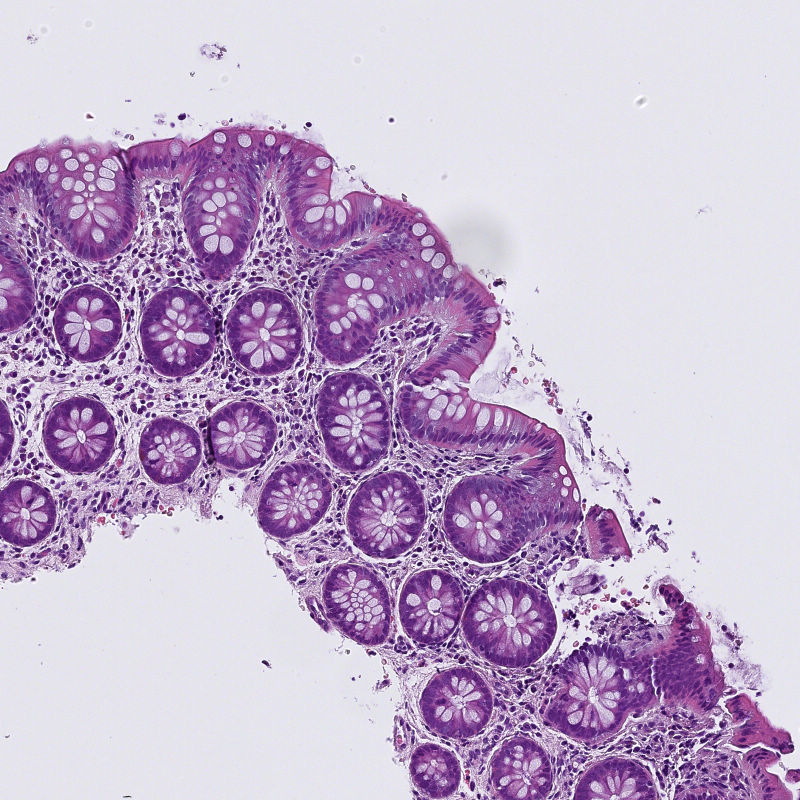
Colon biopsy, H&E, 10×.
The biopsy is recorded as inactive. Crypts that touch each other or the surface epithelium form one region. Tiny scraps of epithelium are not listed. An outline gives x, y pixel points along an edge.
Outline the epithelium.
(0, 172) (0, 333) (19, 328) (35, 305) (32, 278) (11, 233) (11, 221) (20, 210) (35, 211) (70, 253) (97, 263) (131, 240) (144, 185) (178, 178) (184, 187) (182, 217) (201, 270) (218, 281) (230, 275) (247, 252) (265, 188) (275, 182) (290, 229) (301, 243) (322, 250) (356, 237) (371, 238) (326, 274) (315, 296) (320, 352) (330, 362) (348, 364) (367, 352) (385, 326) (416, 314) (449, 318) (450, 332) (401, 389) (398, 406) (406, 429) (426, 445) (496, 450) (523, 461) (509, 476) (472, 476) (452, 491) (445, 503) (444, 528) (454, 548) (473, 561) (494, 564) (551, 530) (581, 529) (600, 562) (630, 552) (613, 510) (586, 506) (564, 440) (555, 430) (510, 407) (474, 399) (461, 385) (496, 344) (502, 316) (494, 296) (455, 261) (448, 242) (422, 211) (363, 191) (335, 199) (334, 163) (321, 147) (282, 131) (234, 126) (199, 140) (174, 137) (128, 148) (62, 140) (23, 152)
(84, 286) (62, 300) (54, 316) (54, 329) (68, 355) (93, 363) (113, 351) (122, 336) (123, 323) (118, 305) (108, 294)
(168, 288) (146, 310) (140, 326) (145, 355) (158, 371) (181, 377) (199, 369) (210, 358) (218, 325) (198, 295) (188, 289)
(259, 288) (241, 298) (229, 315) (228, 341) (235, 358) (247, 369) (269, 376) (292, 366) (305, 335) (292, 302) (278, 290)
(342, 373) (330, 377) (319, 392) (317, 421) (331, 460) (343, 470) (359, 473) (387, 453) (391, 416) (372, 380)
(19, 479) (0, 492) (0, 535) (9, 543) (27, 548) (51, 534) (57, 519) (57, 504) (43, 486)
(0, 398) (0, 468) (6, 462) (16, 438) (10, 414)
(73, 397) (51, 413) (44, 430) (44, 445) (50, 458) (75, 475) (89, 474) (112, 456) (117, 429) (101, 403)
(163, 417) (153, 421) (142, 435) (139, 457) (147, 474) (156, 483) (176, 485) (189, 479) (195, 472) (203, 447) (198, 433) (191, 426) (180, 420)
(252, 402) (225, 406) (210, 420) (206, 444) (211, 456) (225, 467) (241, 471) (258, 466) (273, 448) (277, 426) (268, 411)
(307, 462) (294, 462) (279, 469) (260, 495) (259, 523) (275, 537) (290, 539) (309, 531) (329, 509) (333, 498) (331, 484) (322, 471)
(403, 472) (386, 473) (365, 482) (350, 504) (347, 515) (354, 544) (371, 557) (396, 558) (410, 549) (422, 533) (427, 518) (425, 500) (416, 483)
(335, 568) (323, 588) (328, 617) (354, 641) (368, 647) (382, 644) (390, 634) (393, 620) (386, 586) (373, 571) (363, 566) (343, 564)
(401, 592) (400, 619) (412, 639) (437, 646) (461, 623) (474, 651) (500, 667) (516, 669) (534, 663) (549, 650) (557, 633) (557, 617) (548, 597) (521, 581) (494, 580) (481, 587) (466, 605) (457, 579) (431, 569) (412, 577)
(559, 668) (560, 689) (546, 717) (562, 733) (600, 741) (616, 733) (631, 714) (659, 702) (681, 705) (704, 717) (728, 712) (734, 745) (748, 749) (742, 761) (758, 799) (793, 799) (778, 775) (767, 771) (781, 753) (793, 750) (790, 735) (775, 728) (746, 694) (727, 684) (715, 661) (712, 633) (675, 586) (662, 583) (655, 590) (672, 613) (664, 643) (640, 651) (587, 643)
(420, 746) (412, 755) (410, 775) (416, 786) (432, 798) (449, 797) (458, 789) (462, 777) (459, 761) (443, 746) (434, 743)
(467, 667) (456, 667) (439, 674) (426, 687) (420, 701) (422, 716) (427, 724) (440, 734) (458, 740) (479, 733) (487, 725) (494, 706) (488, 685) (478, 673)
(507, 742) (491, 762) (496, 794) (500, 799) (545, 799) (554, 783) (547, 752) (526, 738)
(574, 797) (657, 799) (657, 790) (653, 779) (640, 764) (630, 759) (610, 758) (599, 762) (579, 782)
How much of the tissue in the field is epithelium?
About 55%.